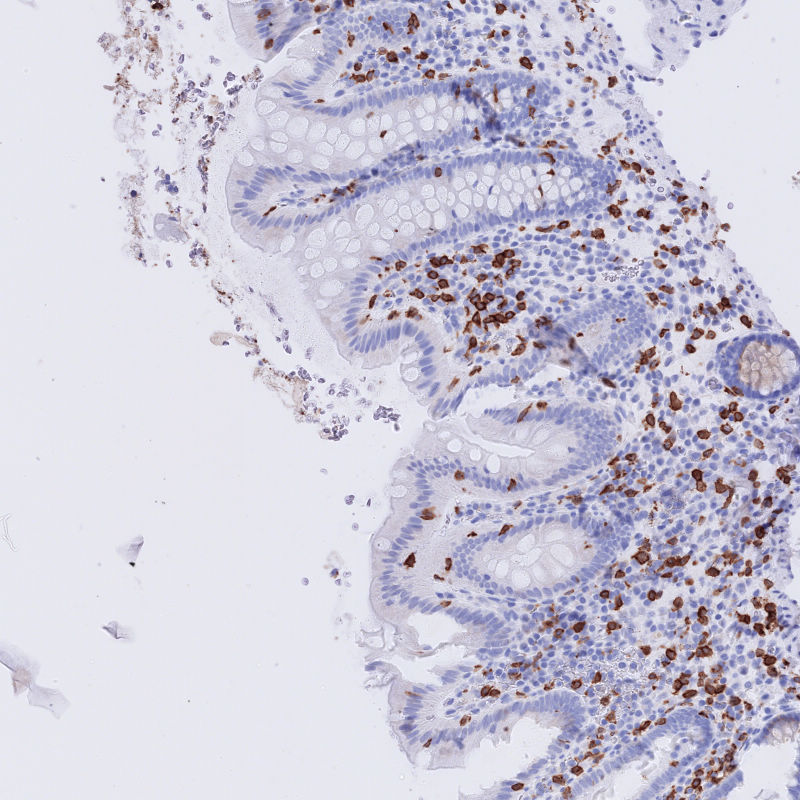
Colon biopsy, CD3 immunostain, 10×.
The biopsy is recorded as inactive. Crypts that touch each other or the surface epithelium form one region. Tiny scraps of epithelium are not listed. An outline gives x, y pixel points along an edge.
Epithelium:
227,0 235,37 261,61 298,36 303,42 286,54 311,67 301,74 285,65 257,90 259,129 243,147 253,161 234,158 224,184 233,231 263,254 290,258 291,272 305,286 305,303 345,360 361,358 362,368 371,370 415,353 413,361 400,363 400,379 431,417 413,452 405,450 389,471 390,488 406,491 390,495 389,513 369,542 367,598 379,629 362,627 365,639 355,641 368,650 364,670 373,688 389,688 387,720 413,766 425,751 431,756 427,770 462,768 464,751 485,737 495,746 508,742 525,716 558,728 545,756 479,795 458,797 516,799 581,741 588,707 562,689 479,717 441,720 436,707 442,697 500,659 512,629 492,610 435,591 418,568 419,552 455,493 517,498 563,487 614,456 623,422 601,404 573,398 469,415 475,435 533,451 502,457 492,473 488,451 462,437 460,425 436,421 456,412 469,389 521,386 549,364 580,380 595,377 649,339 656,314 628,294 601,297 549,326 525,353 462,380 449,368 440,332 423,314 410,310 376,320 372,301 386,275 434,251 501,228 595,214 614,199 620,179 603,158 564,149 497,148 425,162 515,130 562,96 551,80 524,70 426,78 328,102 325,92 350,52 420,38 423,22 409,6 357,12 335,0 324,14 288,16 284,0; excluding 477,661 460,661 448,666 436,665 429,671 433,672 441,682 441,685 438,686 433,683 425,684 406,680 394,665 383,661 380,658 383,656 390,657 393,654 398,654 405,659 413,660 415,657 423,658 432,656 439,649 443,649 446,646 463,645 466,650 463,657 466,658 473,655; excluding 406,621 416,612 424,615 440,613 451,618 466,631 455,633 448,641 433,648 429,644 420,644 418,632; excluding 349,187 328,204 319,205 315,208 281,208 271,201 274,195 289,187 330,186 335,184
735,340 718,356 720,376 734,393 751,400 772,401 799,387 799,347 794,340 775,333
637,521 621,511 538,514 454,540 439,569 468,590 542,601 595,581 629,549; excluding 532,535 534,540 529,550 538,548 542,551 537,560 528,566 521,566 518,562 513,562 511,560 513,555 524,555 526,553 525,551 520,551 518,549 518,543 525,536
713,722 702,710 678,709 549,799 596,799 598,795 604,799 607,789 607,795 612,796 613,776 639,760 642,763 637,768 646,784 628,799 656,799 709,753 716,739
799,710 774,717 752,740 752,743 757,746 774,746 787,741 797,743 795,748 797,755 793,762 796,768 790,774 790,779 795,782 788,783 786,786 789,799 799,799
743,772 740,769 737,769 727,775 705,796 704,799 727,799 729,794 736,787 743,785
Epithelium makes up about 40% of the tissue, in 6 regions, 5 cut by the border.